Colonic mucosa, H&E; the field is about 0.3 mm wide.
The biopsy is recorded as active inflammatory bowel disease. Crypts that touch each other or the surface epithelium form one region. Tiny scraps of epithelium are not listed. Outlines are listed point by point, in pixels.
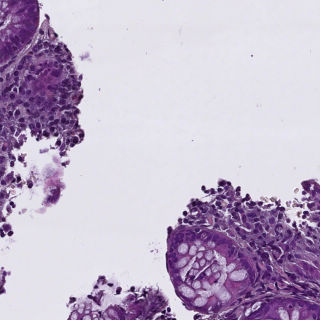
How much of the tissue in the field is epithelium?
About 30%.
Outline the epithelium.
(37, 0) (0, 0) (0, 63) (15, 57) (35, 36) (41, 17)
(170, 235) (166, 267) (186, 308) (215, 315) (251, 296) (257, 283) (255, 266) (235, 241) (202, 226) (182, 226)
(156, 296) (152, 291) (147, 290) (128, 295) (118, 304) (112, 304) (103, 309) (96, 308) (90, 303) (81, 304) (72, 311) (68, 319) (150, 319) (156, 310)
(242, 318) (242, 319) (319, 319) (319, 305) (308, 301) (301, 297) (292, 297) (291, 296) (265, 297) (255, 309) (252, 310)